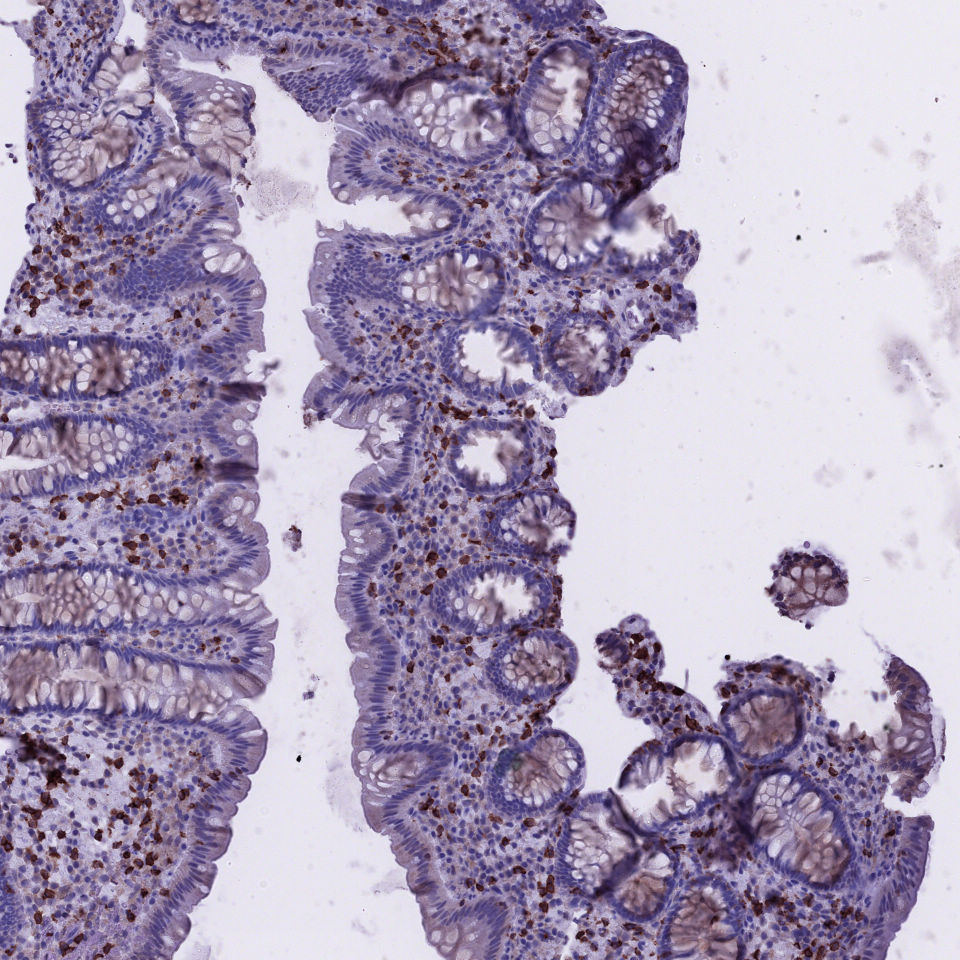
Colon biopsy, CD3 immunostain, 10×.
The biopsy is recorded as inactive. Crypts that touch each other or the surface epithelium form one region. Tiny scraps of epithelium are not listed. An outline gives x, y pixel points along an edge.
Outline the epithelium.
174,0 168,18 141,47 115,38 105,45 80,101 49,92 26,107 26,126 49,183 71,196 92,194 82,215 95,233 133,235 154,226 179,201 195,204 182,236 155,257 125,263 103,279 100,290 108,300 142,313 210,290 226,304 226,320 187,350 112,332 0,341 0,390 50,403 99,402 187,375 211,378 218,392 203,410 163,420 123,409 0,422 0,460 40,462 0,471 0,506 61,499 137,477 167,447 201,442 216,458 218,484 205,519 228,558 219,568 190,574 101,559 35,563 1,573 0,635 47,639 0,640 0,717 134,721 201,729 217,741 220,764 189,805 187,851 124,959 174,959 191,933 190,915 212,891 217,862 234,836 239,800 248,797 250,777 268,751 269,732 246,701 260,699 273,679 279,628 255,590 272,566 268,531 256,519 260,453 253,426 270,372 262,370 256,380 247,369 250,354 267,348 268,292 253,255 238,242 243,231 234,186 256,135 257,92 241,81 182,67 181,61 223,68 235,56 258,58 266,76 307,116 334,127 326,172 333,199 356,205 385,197 409,223 397,234 348,222 339,229 317,226 305,321 324,366 306,387 302,408 317,423 329,419 362,431 359,447 371,460 340,499 344,547 334,595 353,656 357,719 350,766 360,784 363,817 389,841 428,945 442,959 503,959 512,916 507,903 496,896 454,899 434,845 409,813 411,802 447,776 454,761 446,743 394,736 402,649 380,615 375,583 397,544 384,504 412,480 423,401 406,382 359,384 367,362 359,315 383,305 459,323 439,348 439,365 461,394 486,405 526,399 545,365 569,394 601,395 618,371 621,341 605,315 579,306 554,317 542,350 527,330 492,320 506,297 508,276 501,256 487,248 450,246 413,261 387,260 385,249 452,234 464,209 443,192 387,175 377,157 397,148 472,169 497,160 517,141 536,162 559,163 582,148 598,171 624,173 674,127 690,85 688,64 677,47 652,37 625,45 600,71 587,46 561,39 534,59 513,103 435,68 395,75 373,50 350,39 249,33 229,24 225,0; excluding 237,651 228,662 200,662 106,639 113,635 136,637 195,629 220,630 236,640; excluding 470,332 485,335 488,330 491,331 494,342 499,346 497,356 502,364 497,377 482,376 479,370 473,369 467,363 462,363 468,358 464,350 464,341
372,0 388,10 404,14 429,14 448,0
506,0 528,25 548,33 552,33 556,28 562,28 575,20 584,11 589,1
525,226 531,262 556,279 585,276 606,266 614,276 636,281 672,267 687,245 685,233 666,223 656,248 637,253 619,245 616,195 606,183 584,174 560,181 532,209
519,420 473,420 451,436 447,465 466,489 494,494 523,483 531,474 532,434; excluding 464,450 476,446 477,440 480,438 496,439 497,443 492,457 499,465 504,478 500,481 492,481 489,473 482,473 481,468 477,465 472,468 466,465 462,468 459,467 458,462 464,458
578,514 571,502 557,491 530,487 487,509 478,522 478,530 483,541 499,553 532,562 550,562 559,553 572,549
429,589 427,608 445,627 478,638 506,636 485,667 500,698 517,705 544,702 571,685 579,665 576,646 558,630 538,626 555,599 542,574 515,562 460,566; excluding 496,584 500,583 506,588 514,585 518,580 521,580 523,585 520,590 524,597 530,599 528,603 529,607 527,609 518,609 513,605 509,605 498,595
595,638 595,644 602,654 617,663 628,664 630,662 631,653 629,646 619,635 614,632 602,632
782,559 772,593 779,608 788,615 833,607 846,598 846,579 832,559 793,552
871,882 832,795 790,765 765,765 808,737 800,699 773,685 725,706 724,738 684,733 640,746 622,770 618,794 577,798 584,752 551,727 505,750 488,778 489,807 506,817 542,816 571,799 556,849 558,883 633,923 655,920 677,886 680,860 660,834 729,805 741,784 736,754 760,767 738,811 744,836 765,862 816,891 858,892; excluding 666,778 665,783 669,798 667,799 664,796 659,797 657,802 644,813 640,814 635,807 632,807 624,798 623,794 625,792 642,791 648,785 655,783 660,778 664,776
893,655 884,680 895,698 897,716 877,735 858,733 853,738 863,758 894,779 893,796 910,804 923,799 931,789 929,777 940,764 937,745 941,737 934,730 934,704 927,680
0,831 0,944 4,944 25,930 27,915
725,878 701,875 684,885 664,922 659,959 744,959 746,912
929,817 912,817 905,826 895,872 876,895 868,932 853,959 885,959 914,906 929,858 933,830
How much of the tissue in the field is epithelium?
About 55%.